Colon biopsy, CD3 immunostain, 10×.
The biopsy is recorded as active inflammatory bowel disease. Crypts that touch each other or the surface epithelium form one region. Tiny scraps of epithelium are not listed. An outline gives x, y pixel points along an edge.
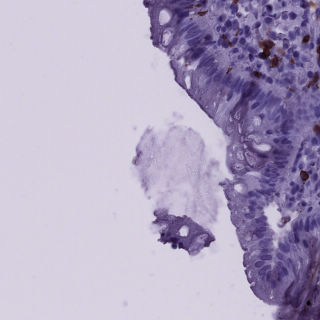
Epithelium makes up about 55% of the tissue, in 2 regions, 1 cut by the border.
Epithelium:
143,0 151,42 226,139 223,195 250,289 276,309 276,319 319,319 319,208 280,237 268,215 302,137 319,123 319,78 282,91 245,75 216,39 211,19 224,0
158,218 165,239 188,251 200,251 210,243 209,233 186,216 164,213